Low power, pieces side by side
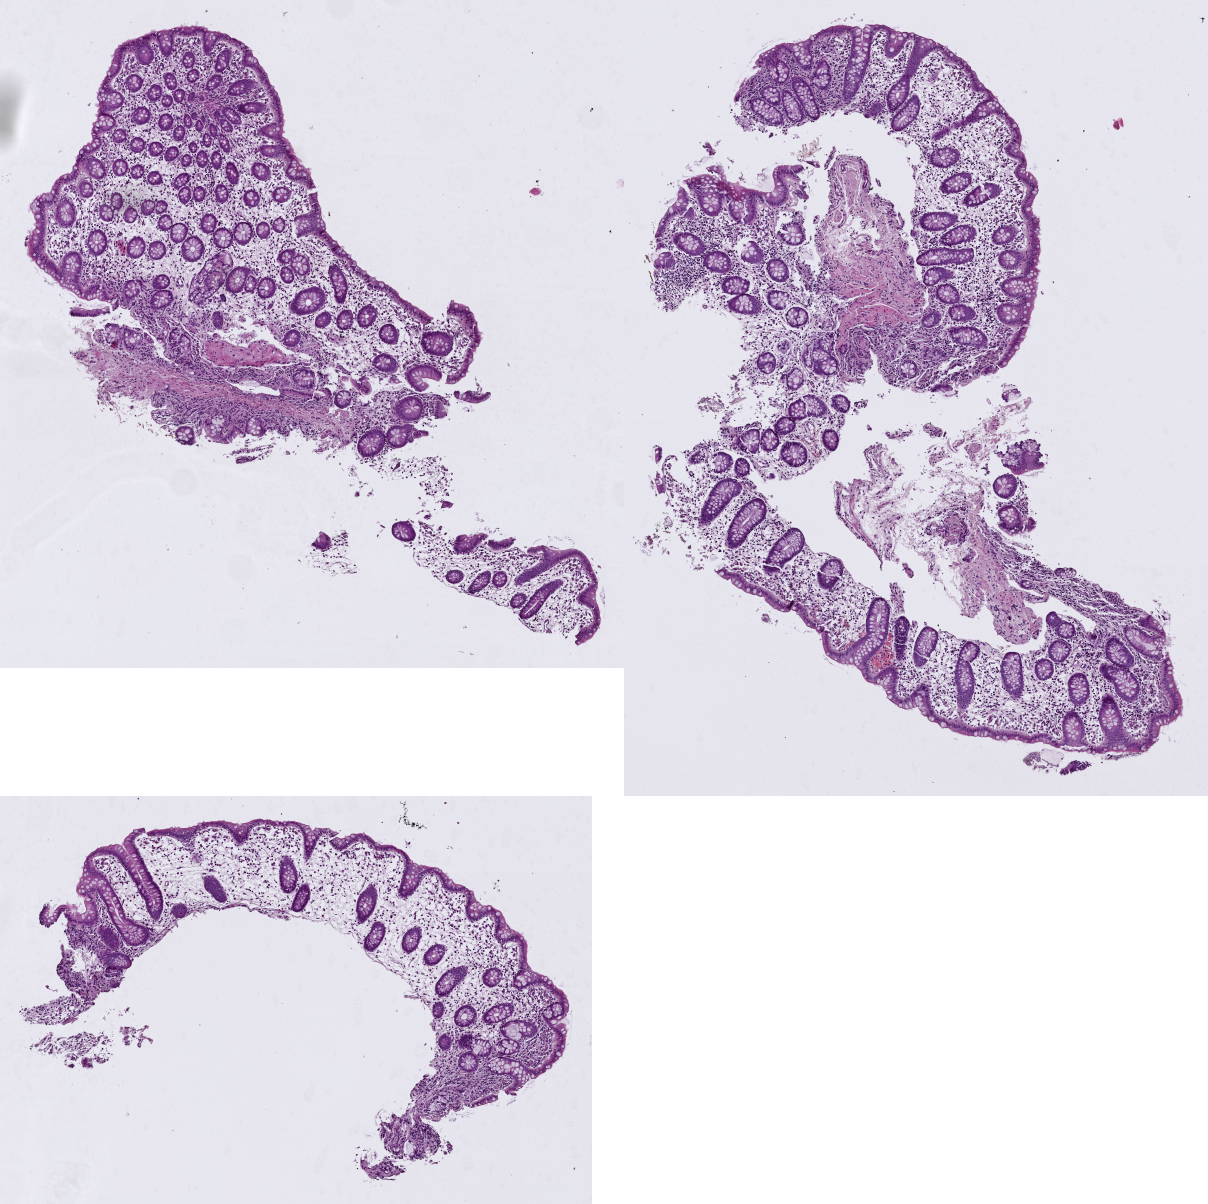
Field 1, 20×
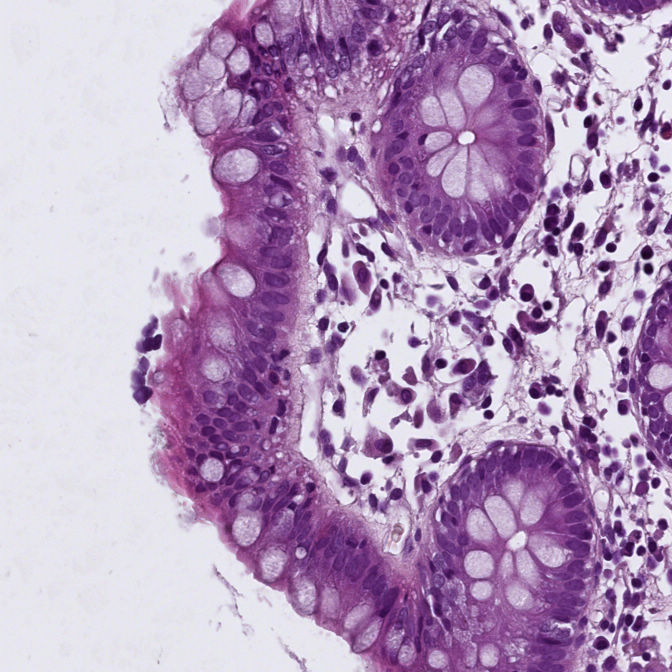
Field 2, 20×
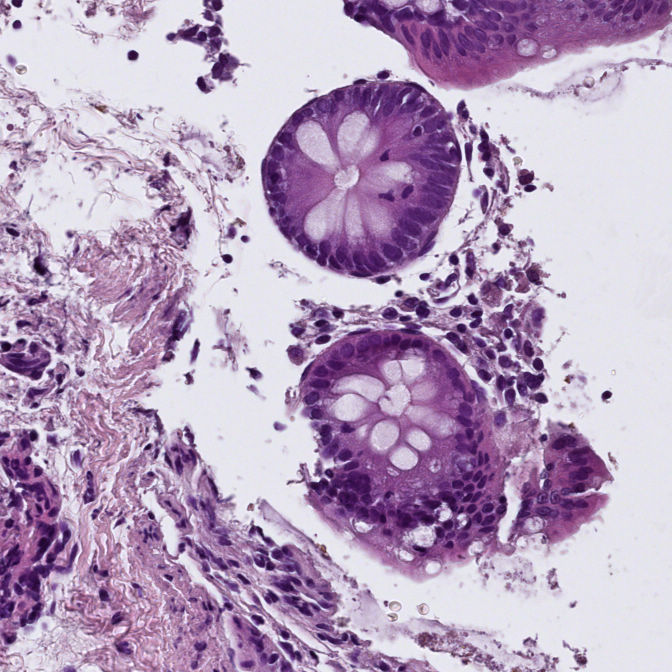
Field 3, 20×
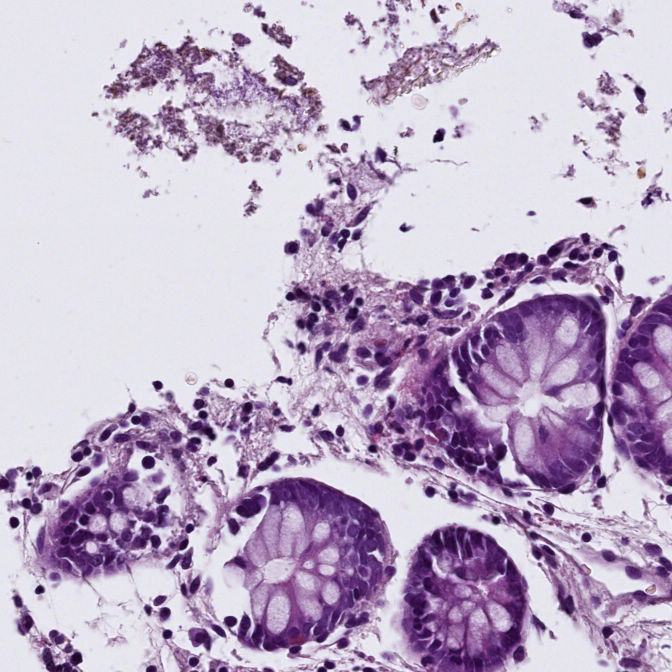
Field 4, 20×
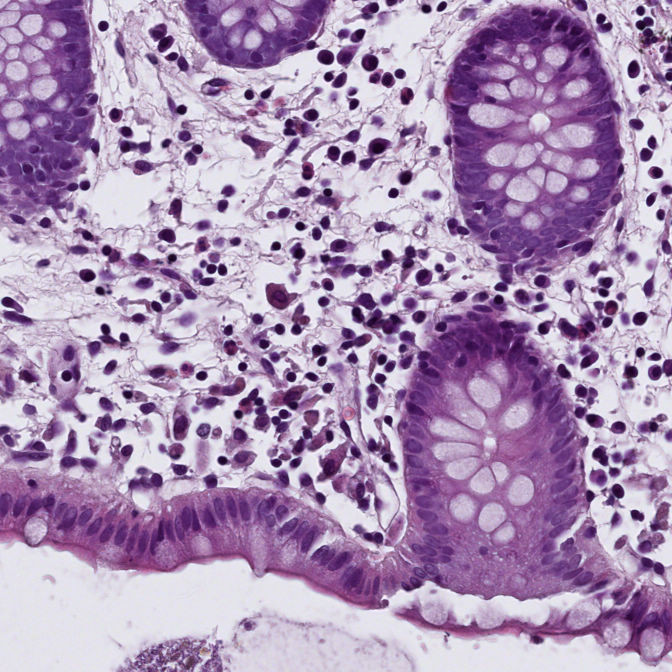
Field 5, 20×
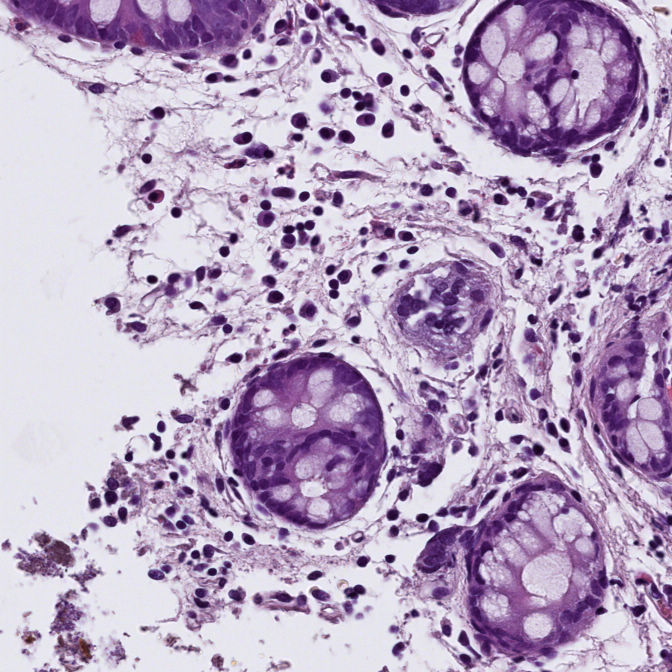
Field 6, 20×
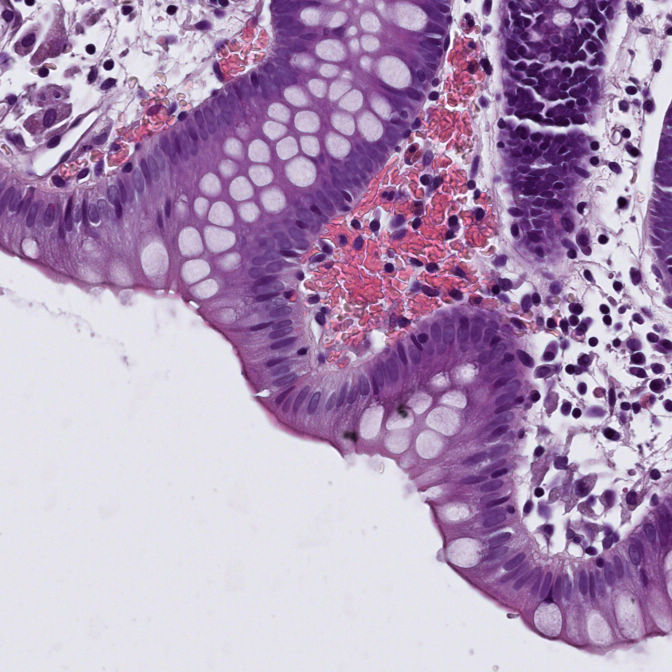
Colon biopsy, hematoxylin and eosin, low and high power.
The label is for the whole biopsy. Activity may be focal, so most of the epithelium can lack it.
Colonic mucosa without active inflammation.